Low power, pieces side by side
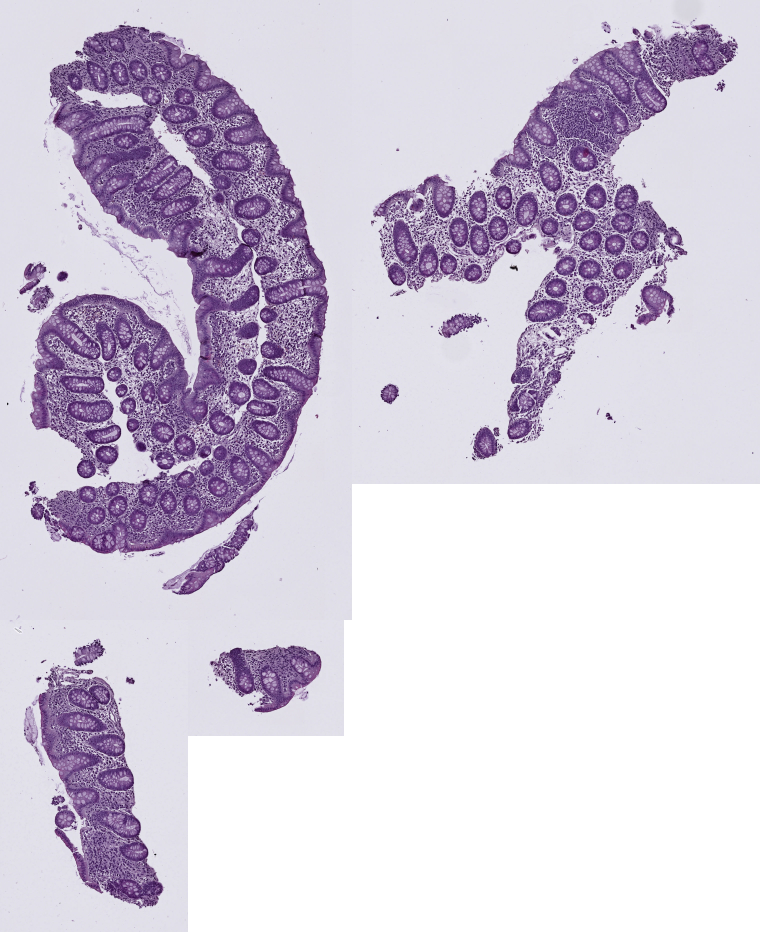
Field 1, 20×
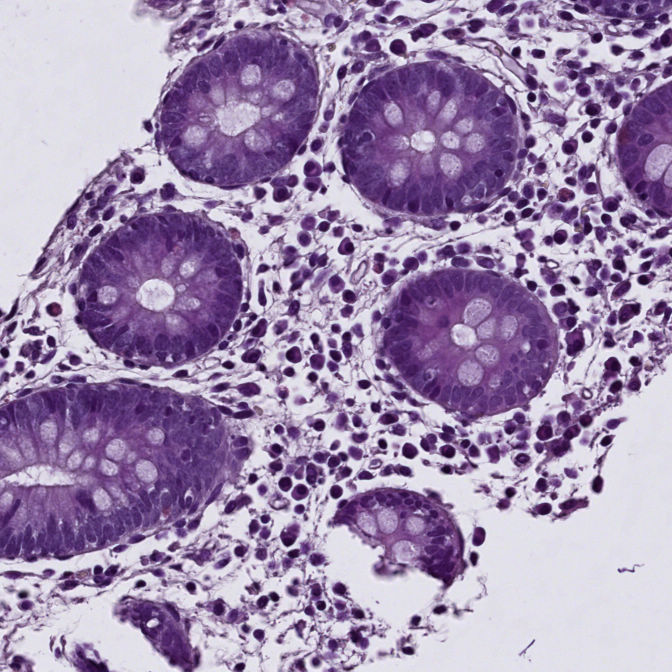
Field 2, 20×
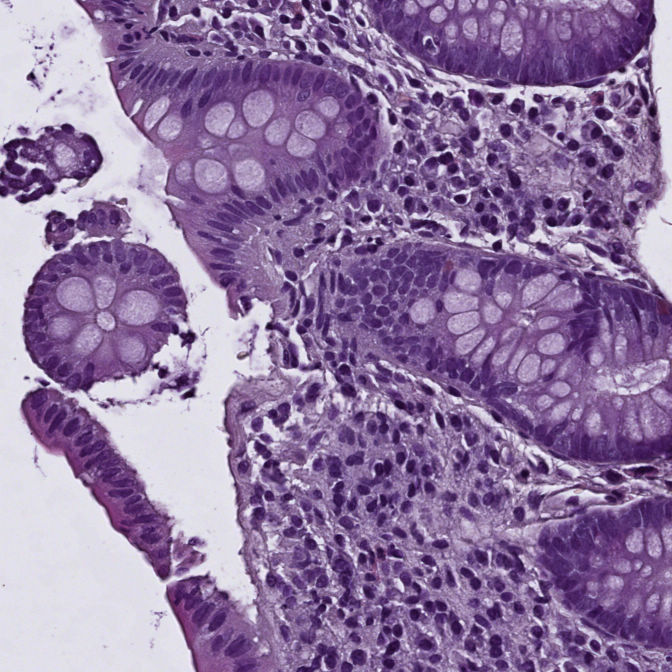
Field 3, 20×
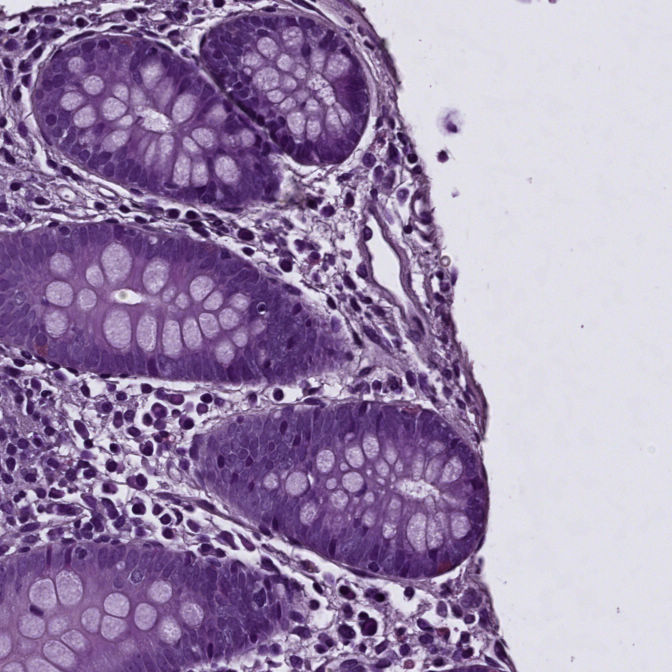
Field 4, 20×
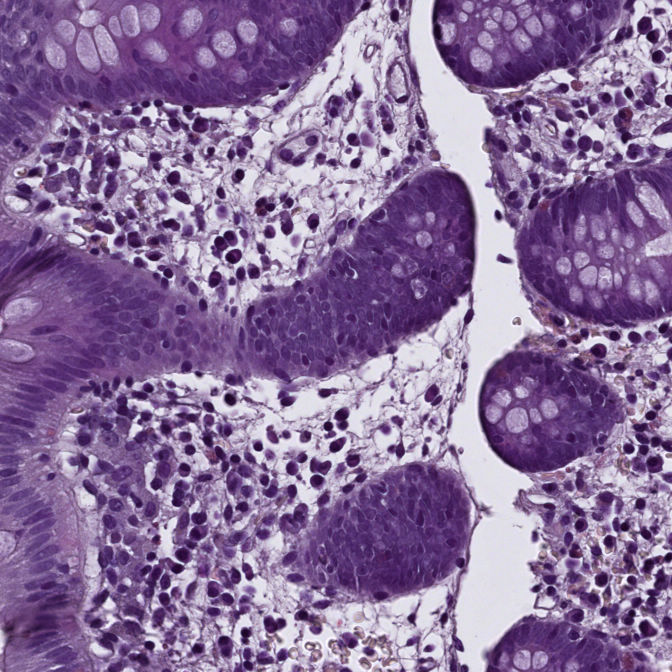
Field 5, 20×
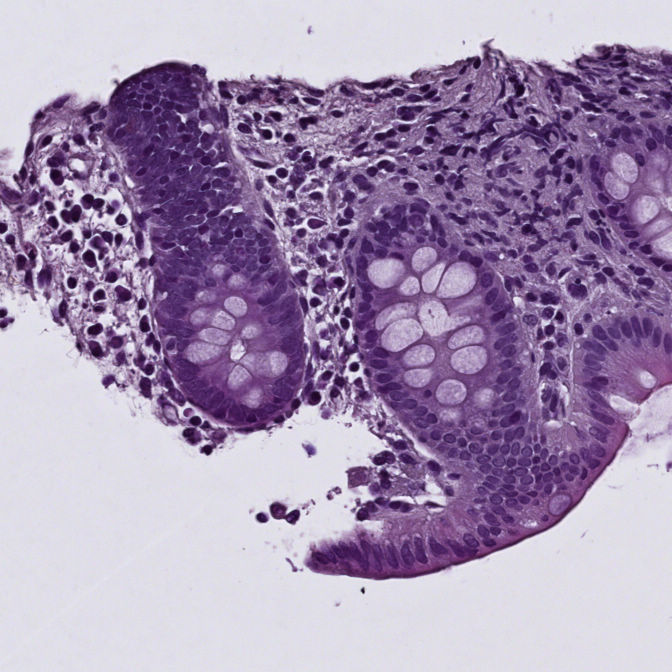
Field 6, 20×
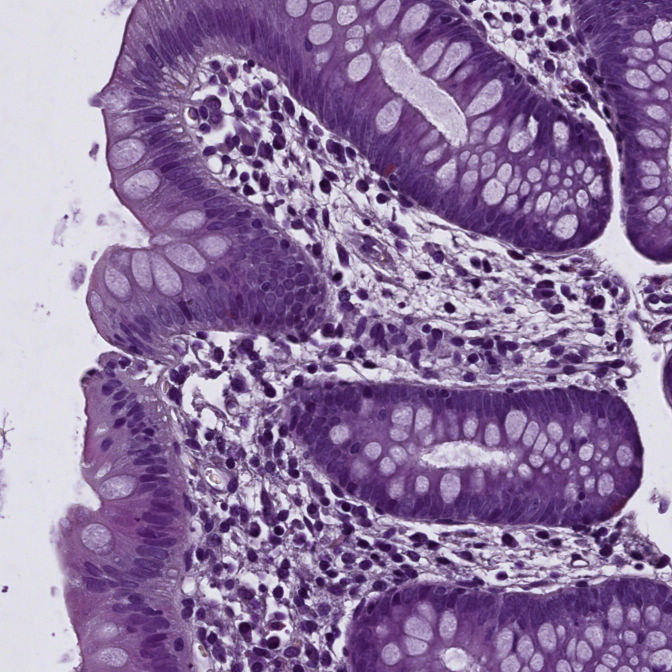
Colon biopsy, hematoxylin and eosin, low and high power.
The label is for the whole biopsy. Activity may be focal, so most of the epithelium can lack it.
Colonic mucosa without active inflammation.